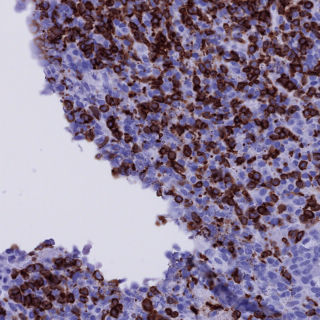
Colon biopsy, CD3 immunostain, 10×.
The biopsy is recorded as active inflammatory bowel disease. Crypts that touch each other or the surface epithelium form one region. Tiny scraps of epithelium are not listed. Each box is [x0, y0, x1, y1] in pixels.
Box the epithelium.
[289, 228, 319, 301]
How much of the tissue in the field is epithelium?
Under 5%.